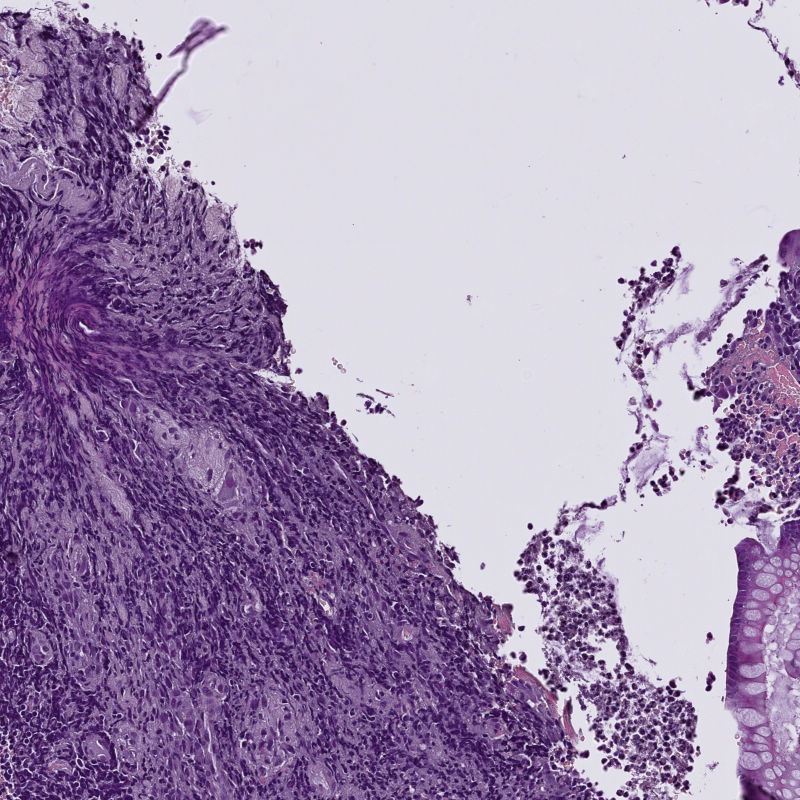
Colon biopsy, H&E, 10×.
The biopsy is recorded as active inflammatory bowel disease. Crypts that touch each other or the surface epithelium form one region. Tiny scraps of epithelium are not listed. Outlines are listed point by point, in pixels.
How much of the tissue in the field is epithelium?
Under 5%.
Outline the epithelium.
799,229 791,231 781,241 778,257 781,261 788,263 799,259
799,520 786,523 776,537 750,537 736,548 726,705 742,732 741,799 799,799 799,725 795,746 782,750 772,723 768,648 775,645 785,654 781,665 799,682